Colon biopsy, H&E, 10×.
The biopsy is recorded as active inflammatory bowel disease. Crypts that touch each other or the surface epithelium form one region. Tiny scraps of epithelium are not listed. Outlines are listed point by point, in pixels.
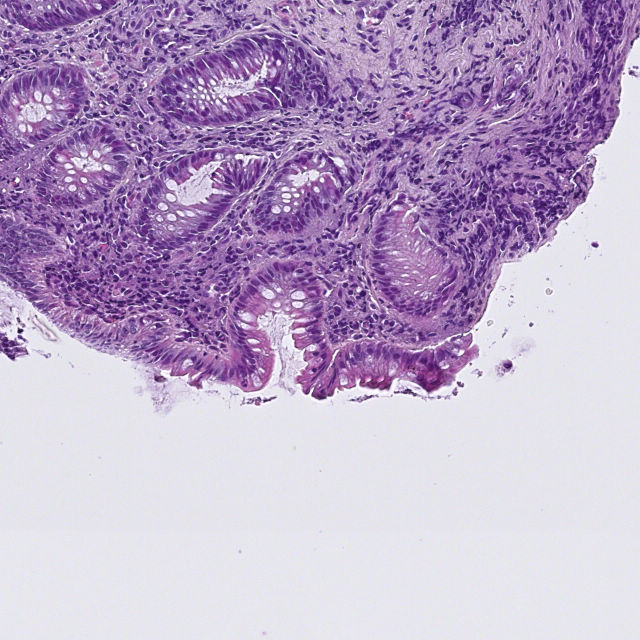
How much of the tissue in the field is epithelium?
About 35%.
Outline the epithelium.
81,67 45,66 9,84 0,96 0,166 54,136 79,114 89,95
7,6 25,28 50,32 100,16 120,0 7,0
109,126 94,123 67,136 37,171 33,185 38,201 65,211 106,197 125,177 130,163 127,145
332,81 320,60 296,41 274,32 254,33 169,70 156,85 155,100 171,122 221,127 323,104
0,218 0,279 60,331 98,352 120,355 151,367 157,382 167,380 161,374 162,370 170,370 171,376 187,374 187,383 198,389 202,388 203,380 235,386 246,392 262,389 272,375 275,352 261,321 277,314 288,316 291,337 296,348 303,352 306,365 298,381 304,391 318,399 357,385 383,390 394,379 409,381 431,392 451,383 468,362 479,356 477,346 472,343 473,336 468,333 420,352 382,342 358,341 335,353 325,336 325,302 320,282 312,270 298,260 268,262 246,282 229,313 228,352 224,356 175,342 171,330 157,314 124,319 115,326 108,326 88,308 65,304 45,282 43,262 54,250 53,237 20,219
267,162 262,158 241,158 239,152 230,147 203,150 179,159 154,178 146,190 135,218 140,234 159,254 185,249 201,241 232,204 257,184 268,168; excluding 219,160 220,165 210,177 213,181 211,186 214,192 206,198 205,202 183,204 176,194 178,187 186,183 193,172 202,165
357,163 349,155 329,149 299,154 282,167 260,194 252,213 253,222 277,238 312,232 331,216 356,183
400,193 377,217 368,263 381,296 400,315 420,324 445,307 460,286 460,270 435,241 417,200